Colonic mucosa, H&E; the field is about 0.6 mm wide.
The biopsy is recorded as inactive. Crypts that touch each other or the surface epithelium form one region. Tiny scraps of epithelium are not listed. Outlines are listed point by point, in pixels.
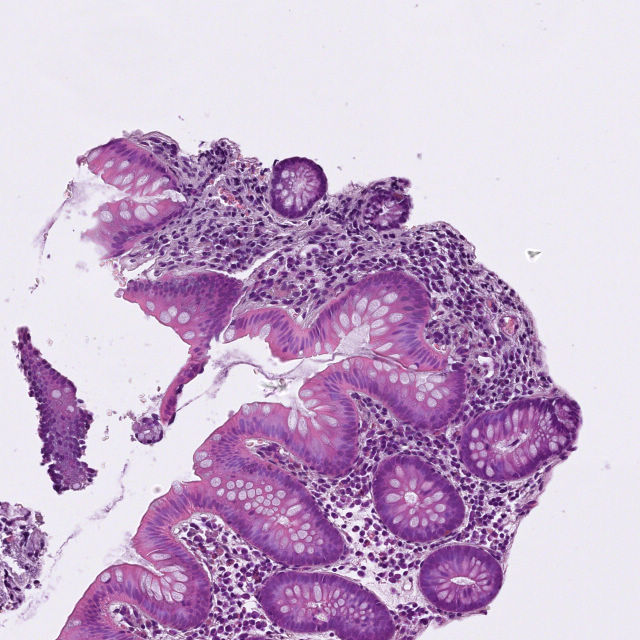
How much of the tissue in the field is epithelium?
About 50%.
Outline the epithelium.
(123, 138) (92, 149) (87, 157) (93, 173) (125, 194) (97, 210) (97, 223) (89, 233) (110, 261) (121, 259) (143, 237) (185, 217) (191, 189) (163, 163)
(303, 157) (281, 162) (273, 169) (270, 180) (271, 206) (276, 213) (290, 220) (307, 215) (326, 195) (329, 185) (322, 168)
(382, 190) (369, 199) (364, 213) (373, 228) (380, 232) (389, 232) (401, 228) (408, 221) (412, 204) (404, 194) (393, 190)
(22, 328) (17, 349) (20, 367) (39, 413) (42, 458) (49, 465) (48, 474) (55, 491) (62, 493) (90, 482) (95, 475) (94, 470) (80, 460) (94, 418) (83, 408) (73, 382) (33, 346) (28, 330)
(423, 286) (400, 271) (369, 275) (331, 302) (315, 320) (302, 324) (276, 306) (238, 312) (235, 304) (241, 284) (222, 273) (166, 274) (129, 281) (123, 297) (171, 328) (189, 346) (186, 364) (162, 400) (160, 418) (167, 424) (176, 416) (184, 386) (208, 363) (212, 340) (218, 342) (222, 337) (226, 344) (257, 336) (275, 357) (286, 362) (332, 353) (345, 337) (366, 329) (368, 351) (333, 362) (308, 378) (298, 393) (304, 408) (259, 401) (233, 413) (193, 456) (198, 478) (174, 486) (142, 518) (132, 545) (144, 562) (114, 564) (104, 570) (56, 639) (141, 639) (117, 623) (117, 604) (134, 605) (163, 626) (180, 631) (201, 625) (213, 601) (211, 584) (176, 535) (179, 525) (195, 515) (218, 516) (245, 541) (282, 564) (316, 567) (337, 561) (345, 543) (335, 525) (300, 482) (256, 456) (248, 443) (277, 442) (316, 472) (340, 476) (353, 465) (360, 444) (360, 418) (353, 392) (373, 396) (397, 418) (420, 430) (433, 432) (446, 427) (465, 401) (467, 372) (464, 364) (436, 351) (426, 340) (431, 303)
(387, 459) (374, 475) (373, 499) (392, 533) (424, 543) (450, 534) (463, 522) (466, 510) (460, 495) (436, 468) (410, 455)
(579, 406) (566, 396) (528, 397) (488, 411) (463, 430) (460, 456) (483, 480) (523, 479) (572, 449) (582, 422)
(261, 590) (260, 601) (271, 621) (293, 633) (391, 639) (396, 629) (379, 598) (347, 577) (286, 571) (272, 577)
(430, 555) (421, 567) (418, 586) (440, 610) (468, 614) (486, 607) (498, 595) (504, 575) (497, 560) (483, 549) (451, 545)